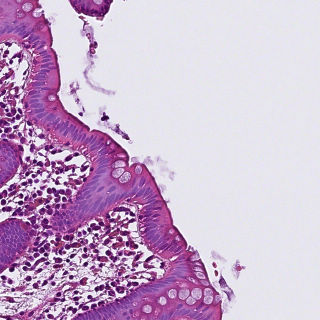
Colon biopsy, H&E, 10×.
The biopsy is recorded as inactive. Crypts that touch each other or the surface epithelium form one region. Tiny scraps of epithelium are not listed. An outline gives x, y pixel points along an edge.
Epithelium makes up about 45% of the tissue, in 4 regions, 4 cut by the border.
Epithelium:
0,0 0,44 14,43 28,56 27,115 90,164 82,187 53,215 51,228 69,231 119,206 131,206 145,244 166,263 160,276 72,319 222,319 220,295 204,264 175,226 149,169 132,160 112,137 91,128 63,105 60,65 40,0
77,12 83,13 90,17 99,18 105,15 109,11 111,4 114,0 69,0
29,223 16,218 0,222 0,274 30,245 35,231
9,140 0,140 0,190 14,177 22,161 21,148